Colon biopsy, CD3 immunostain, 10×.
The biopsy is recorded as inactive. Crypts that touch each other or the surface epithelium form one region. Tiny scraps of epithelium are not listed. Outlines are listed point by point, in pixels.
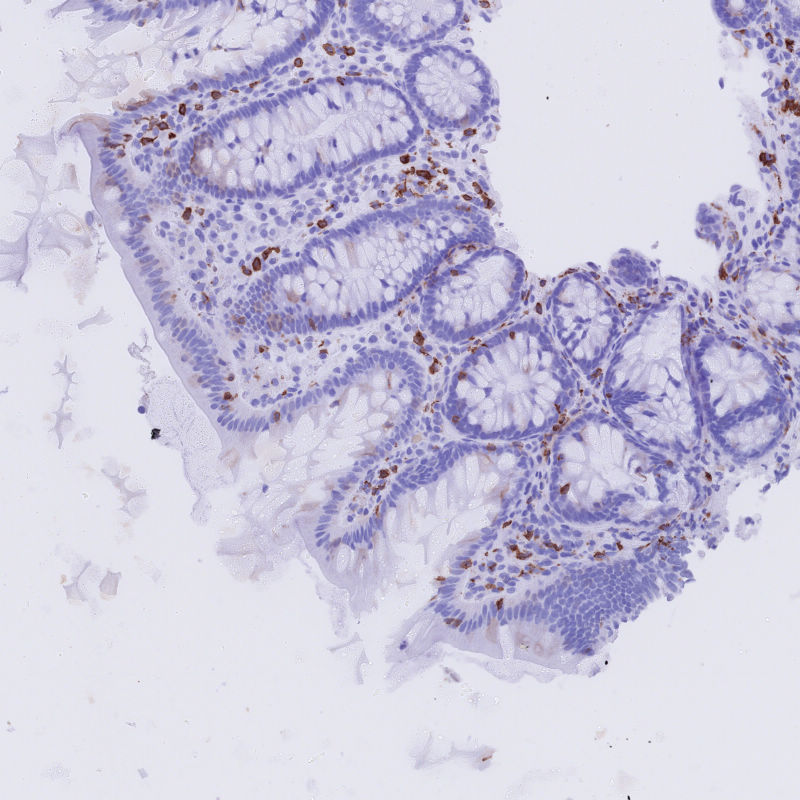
Epithelium makes up about 65% of the tissue, in 7 regions, 5 cut by the border.
Epithelium:
48,11 54,19 88,9 85,31 97,44 130,23 160,32 131,53 83,53 77,67 73,55 62,55 76,91 94,87 99,99 113,99 113,111 81,114 59,138 80,142 89,157 93,208 84,224 104,230 154,339 216,434 220,480 236,483 242,462 258,457 261,439 280,449 260,469 261,481 239,493 239,516 271,512 281,522 273,541 297,542 341,590 384,595 390,583 409,585 396,577 403,573 393,544 412,541 414,515 439,522 414,541 427,561 435,530 450,528 481,498 490,506 485,524 450,543 435,566 434,593 416,617 421,641 492,659 511,647 515,661 577,673 650,603 670,602 694,582 687,538 666,536 629,557 568,564 522,596 470,601 464,592 531,481 531,457 519,443 547,433 577,397 559,345 582,373 607,365 602,392 613,416 590,410 560,428 551,447 550,506 571,525 633,529 707,506 703,483 682,465 706,433 738,466 764,460 786,438 794,411 765,352 721,330 694,345 688,309 664,299 623,334 615,297 596,275 572,269 549,295 553,334 534,318 475,347 452,376 444,415 472,441 418,459 368,517 344,525 343,509 364,476 414,435 426,402 425,366 401,348 373,347 261,411 241,399 234,365 251,349 376,323 421,285 427,332 446,344 475,340 521,305 524,261 497,240 482,209 426,195 313,237 294,259 237,286 216,328 189,308 156,237 156,219 190,201 284,200 402,156 422,136 424,120 442,132 474,127 492,107 492,73 473,52 442,42 464,21 464,0 350,0 356,31 413,52 404,91 381,77 320,77 223,113 144,174 128,159 138,128 185,99 257,82 296,59 324,33 338,0 64,0; excluding 365,399 366,409 359,418 366,423 367,428 359,435 361,440 358,448 349,454 352,460 350,464 318,473 317,466 322,460 315,458 314,454 323,451 319,444 308,451 293,454 296,445 284,443 285,437 292,435 299,427 298,423 303,416 308,416 312,420 315,431 324,431 320,439 322,443 328,439 335,439 339,434 337,430 343,429 345,426 341,424 345,420 341,414 347,405 350,404 353,408 360,399; excluding 189,62 188,67 184,68 182,71 183,79 180,82 172,82 162,90 156,87 149,87 142,89 136,95 128,97 123,96 123,93 132,87 132,81 125,75 128,58 134,57 137,65 141,68 143,65 143,55 150,57 157,54 159,57 154,65 156,68 163,71 169,78 173,77 173,72 182,60 187,60; excluding 280,33 278,36 281,42 278,44 273,42 269,46 263,46 255,50 249,43 241,46 234,46 229,50 233,58 227,61 223,66 216,65 209,73 202,68 203,59 206,53 218,51 224,47 221,42 222,33 224,31 225,23 231,18 241,14 247,14 255,22 255,27 257,29 264,26 270,26
712,9 721,23 732,29 740,29 754,22 770,0 712,0
775,0 775,10 781,29 790,37 799,39 799,0
614,258 610,263 610,272 616,279 632,288 641,288 648,283 652,276 652,269 643,255 631,251
703,204 699,208 697,215 699,235 719,251 727,240 728,218 719,209 709,204
799,133 795,137 790,149 789,160 785,171 787,189 792,198 799,202
742,269 735,284 744,314 766,333 799,338 799,272 779,262 759,262